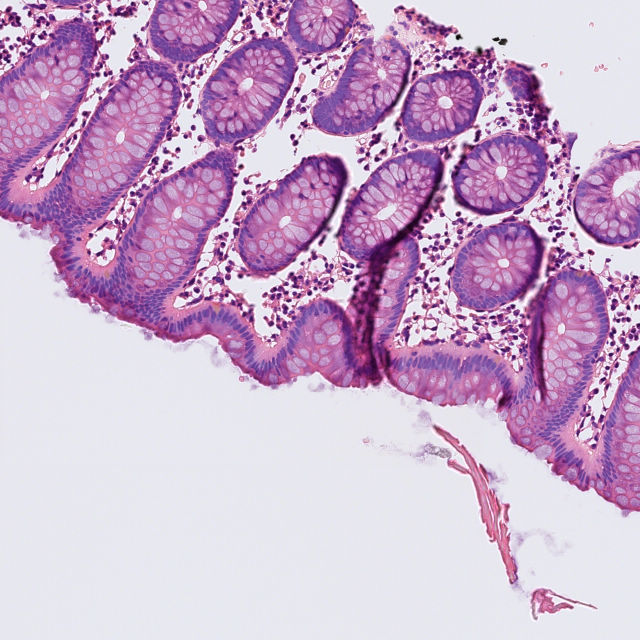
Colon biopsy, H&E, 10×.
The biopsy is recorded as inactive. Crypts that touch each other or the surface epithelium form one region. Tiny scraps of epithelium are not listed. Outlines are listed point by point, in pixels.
Epithelium:
(0, 77) (0, 217) (46, 236) (70, 296) (165, 340) (210, 335) (235, 365) (268, 387) (317, 372) (345, 389) (387, 382) (441, 406) (490, 399) (514, 443) (580, 490) (593, 489) (620, 509) (639, 512) (639, 347) (606, 415) (599, 450) (591, 455) (576, 439) (611, 331) (608, 297) (596, 276) (565, 269) (540, 290) (529, 310) (529, 361) (519, 375) (484, 350) (397, 344) (422, 263) (421, 224) (445, 176) (438, 155) (410, 151) (371, 174) (348, 200) (337, 233) (363, 271) (349, 308) (328, 298) (311, 300) (267, 346) (244, 314) (220, 300) (174, 306) (232, 201) (237, 159) (228, 150) (212, 151) (154, 187) (106, 264) (87, 246) (176, 119) (182, 93) (175, 74) (152, 60) (122, 74) (61, 170) (33, 190) (24, 183) (28, 169) (74, 124) (87, 95) (96, 35) (81, 20) (61, 23)
(150, 42) (158, 54) (176, 64) (195, 62) (225, 40) (239, 17) (241, 0) (159, 0) (149, 21)
(280, 40) (260, 37) (246, 43) (206, 82) (199, 113) (215, 142) (228, 145) (250, 138) (280, 110) (297, 67) (294, 55)
(287, 29) (302, 51) (321, 55) (340, 47) (359, 13) (354, 0) (295, 0) (289, 10)
(312, 111) (317, 128) (349, 137) (373, 130) (402, 102) (400, 121) (408, 138) (432, 144) (469, 130) (485, 94) (477, 78) (465, 69) (412, 79) (409, 49) (394, 36) (361, 43) (348, 59) (336, 88)
(508, 70) (504, 75) (504, 83) (513, 93) (523, 99) (533, 99) (534, 92) (532, 80) (521, 70)
(341, 159) (328, 154) (305, 158) (251, 207) (236, 250) (252, 275) (268, 277) (285, 269) (328, 229) (349, 181)
(529, 223) (486, 227) (458, 251) (449, 280) (460, 305) (478, 312) (522, 298) (535, 285) (546, 249)
(536, 138) (504, 132) (464, 153) (452, 173) (457, 203) (484, 217) (529, 203) (549, 170) (548, 154)
(639, 146) (598, 162) (575, 189) (575, 218) (600, 244) (618, 247) (639, 238) (639, 181) (632, 191) (618, 197) (613, 191) (614, 183) (626, 172) (639, 171)
Epithelium makes up about 65% of the tissue, in 10 regions, 4 cut by the border.